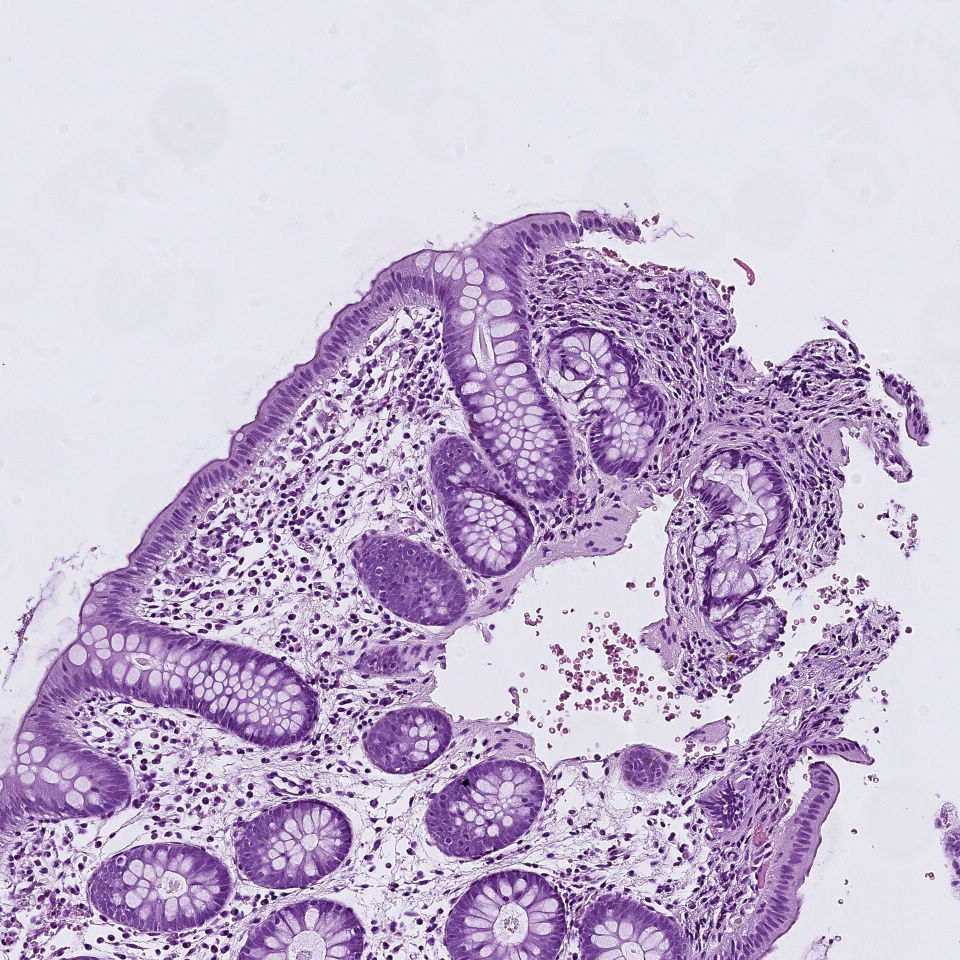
Colonic mucosa, H&E; the field is about 0.9 mm wide.
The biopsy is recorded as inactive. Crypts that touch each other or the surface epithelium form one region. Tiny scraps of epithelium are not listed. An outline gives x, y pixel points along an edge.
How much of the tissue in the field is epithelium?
About 40%.
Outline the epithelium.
635,220 596,209 573,217 564,211 526,216 489,231 468,251 406,256 399,272 381,272 334,317 312,359 272,388 272,399 233,434 227,455 194,474 149,525 126,565 92,585 78,634 49,665 15,735 12,767 0,776 0,862 33,816 96,818 131,796 123,768 66,727 69,711 95,692 195,713 269,750 296,744 315,727 318,696 282,659 153,625 136,608 198,517 251,473 315,390 403,307 435,304 442,311 444,365 494,467 523,497 541,504 568,488 574,449 536,373 525,273 540,253 577,243 585,231 637,241
564,330 548,347 559,373 584,383 578,395 590,408 590,454 609,476 635,476 664,430 667,406 642,379 635,355 610,331 587,325
880,371 879,374 882,378 885,393 906,408 904,422 908,435 915,439 919,445 925,444 923,438 928,433 929,428 927,418 920,409 922,401 911,399 910,384 907,382 904,383 902,381 897,381 892,374 886,376 882,371
451,436 432,449 429,461 447,538 473,571 488,578 505,575 532,543 533,523 471,443
720,448 700,464 688,486 718,533 703,552 707,561 703,591 709,608 727,611 715,625 718,634 733,651 752,660 767,655 785,632 783,611 768,606 760,594 762,564 785,535 792,500 782,473 771,461 753,452; excluding 720,471 729,474 735,472 744,473 748,491 765,519 761,540 757,549 748,559 738,565 737,575 734,578 731,577 733,568 732,560 724,560 722,558 724,548 730,536 730,530 736,530 740,526 746,526 751,530 755,527 753,519 757,514 755,512 745,512 741,509 745,504 742,497 729,483 717,479
361,537 352,553 352,564 368,590 385,607 424,627 448,628 460,621 468,609 469,597 461,577 447,561 402,536 373,532
420,650 417,646 373,648 360,657 356,668 358,671 376,678 401,676 409,673 419,664
443,713 432,707 411,706 387,714 364,742 368,758 392,775 423,770 446,752 453,736 451,723
539,771 525,762 495,759 454,780 433,797 424,817 435,846 449,857 474,860 514,843 542,809 546,787
867,747 844,737 814,747 819,759 809,765 809,787 776,843 763,900 751,918 710,954 692,958 674,920 633,899 608,895 583,920 583,959 762,959 797,920 802,904 799,889 812,868 821,827 840,790 839,778 825,759 839,757 871,766 875,759
635,746 621,759 622,777 627,785 647,794 663,787 669,778 670,766 662,754 651,747
88,881 89,897 101,913 144,933 200,927 224,908 233,889 222,860 199,846 172,842 120,853; excluding 159,893 161,881 164,874 167,872 178,874 186,882 187,890 179,896 162,898
345,814 319,799 265,811 245,826 235,845 241,870 256,885 274,890 314,885 350,853 354,833
560,893 544,876 524,869 474,882 445,926 443,943 451,959 555,959 568,927; excluding 510,904 520,907 527,918 526,934 518,943 504,943 496,936 496,921 501,911
729,779 720,781 700,799 700,804 710,825 717,830 731,828 739,810 738,788 736,783
366,932 350,907 310,898 273,913 248,937 238,959 290,959 292,942 309,930 324,942 324,959 362,959